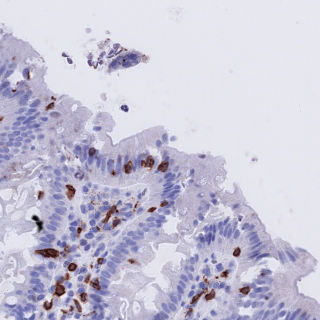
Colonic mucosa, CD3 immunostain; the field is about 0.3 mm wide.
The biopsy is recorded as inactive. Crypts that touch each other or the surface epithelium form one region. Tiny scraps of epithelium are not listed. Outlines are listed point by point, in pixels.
Epithelium:
(0, 27) (0, 191) (12, 190) (0, 241) (10, 228) (35, 229) (33, 266) (20, 250) (0, 250) (0, 319) (37, 319) (78, 187) (142, 183) (149, 200) (91, 282) (81, 319) (174, 319) (217, 253) (235, 259) (238, 274) (216, 319) (319, 319) (318, 301) (298, 287) (316, 258) (273, 238) (236, 183) (220, 186) (223, 158) (178, 150) (159, 126) (114, 143) (112, 116) (52, 91) (43, 57); excluding (176, 244) (176, 250) (183, 253) (186, 258) (180, 262) (179, 267) (174, 267) (170, 262) (168, 262) (163, 267) (162, 274) (168, 281) (168, 287) (165, 291) (160, 289) (157, 291) (154, 301) (156, 309) (148, 310) (144, 306) (144, 301) (136, 297) (136, 293) (140, 290) (145, 289) (151, 281) (151, 279) (142, 271) (142, 268) (155, 258) (155, 253) (152, 250) (150, 244)
Epithelium makes up about 75% of the tissue, in 1 region, 1 cut by the border.